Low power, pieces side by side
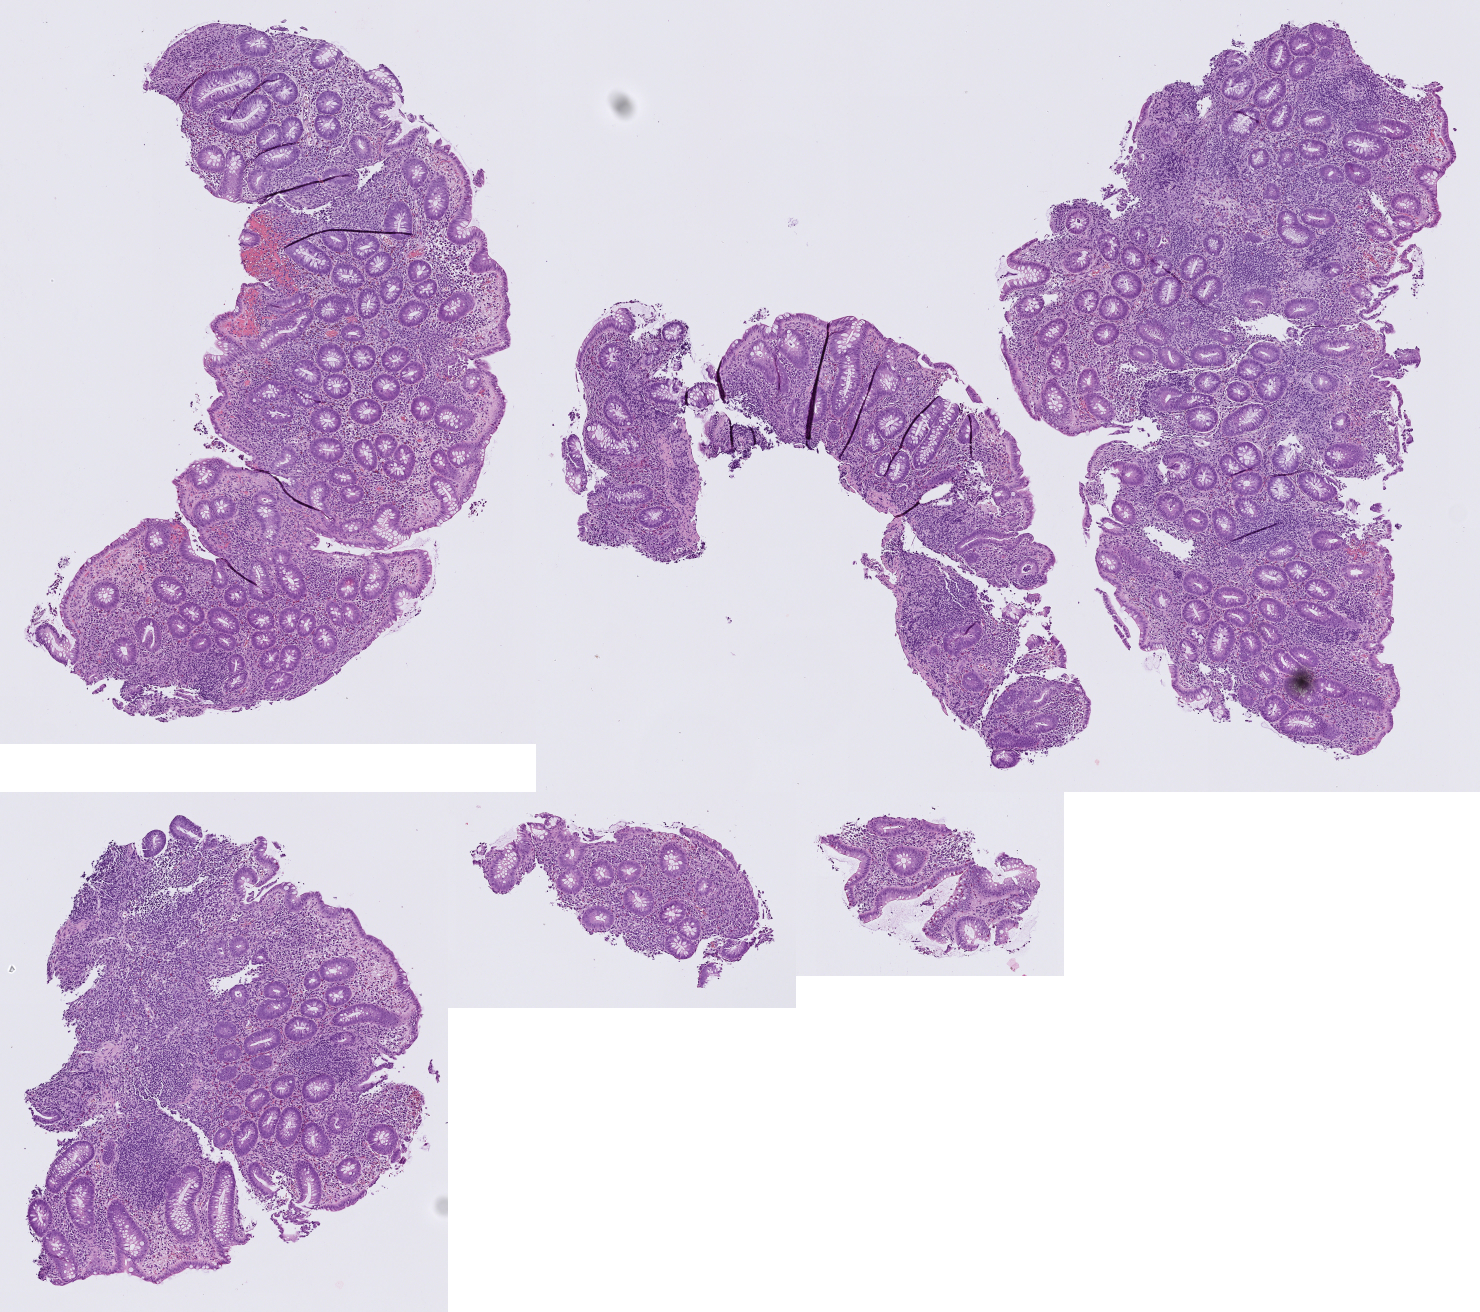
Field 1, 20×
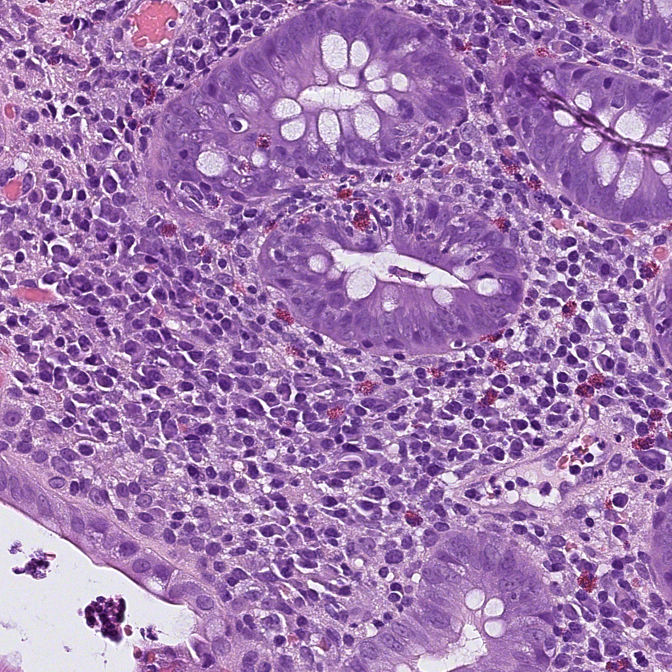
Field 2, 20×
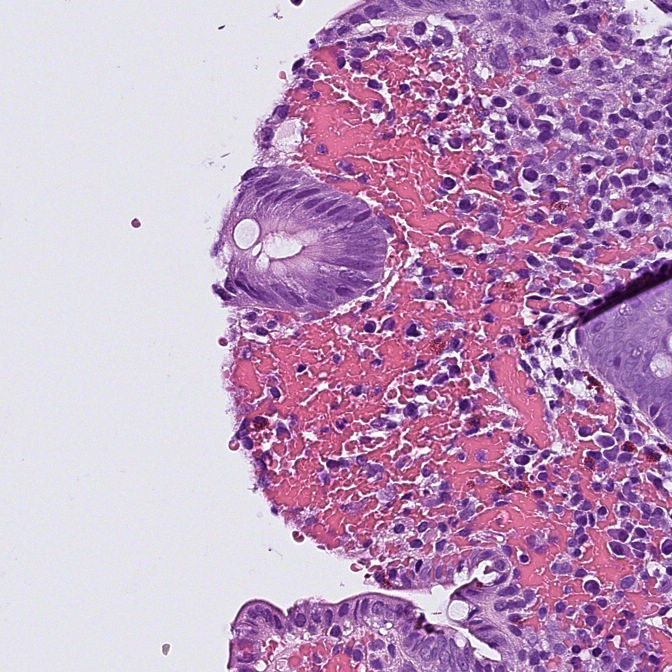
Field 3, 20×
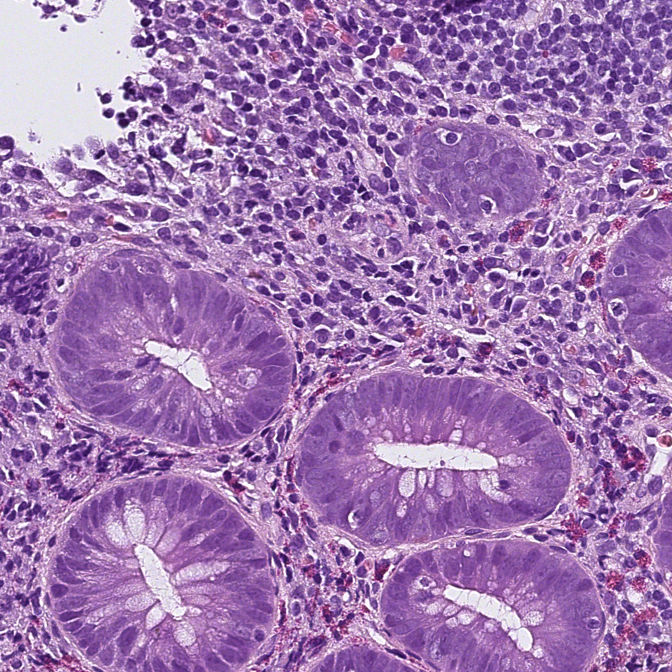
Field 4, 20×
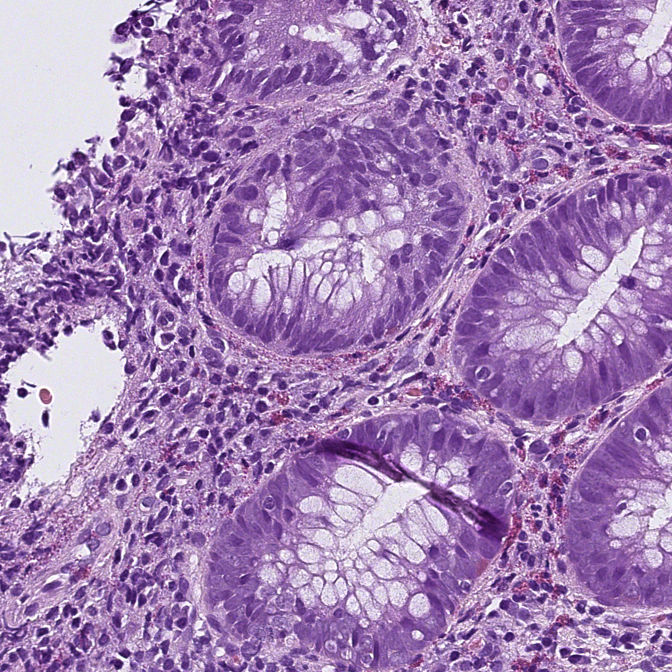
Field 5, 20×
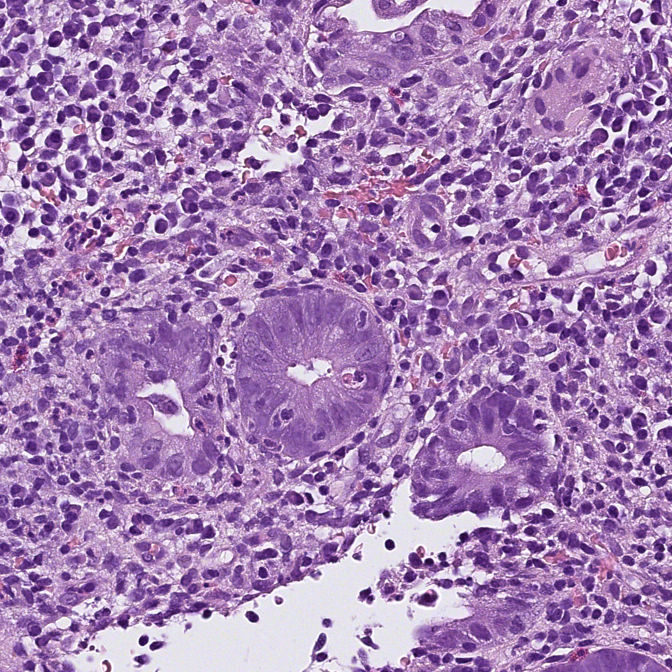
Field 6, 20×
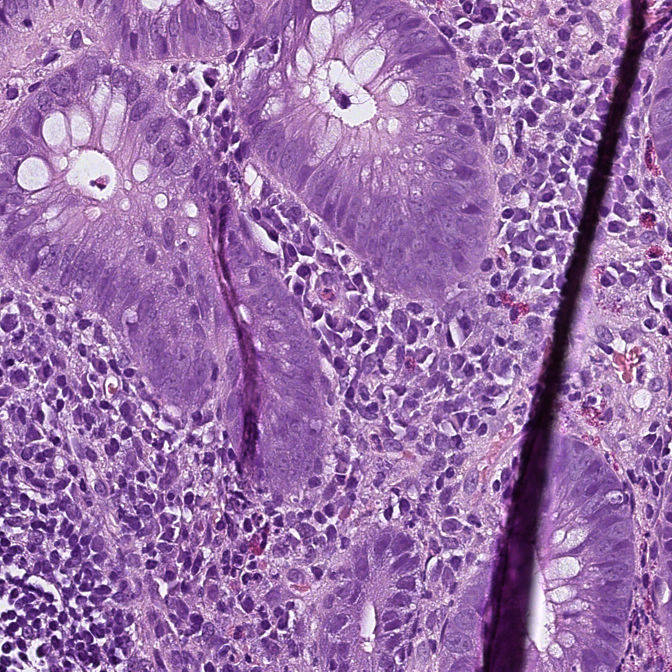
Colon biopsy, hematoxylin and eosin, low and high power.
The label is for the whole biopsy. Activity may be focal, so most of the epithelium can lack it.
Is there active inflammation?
Active colitis: neutrophils are present within the epithelium.